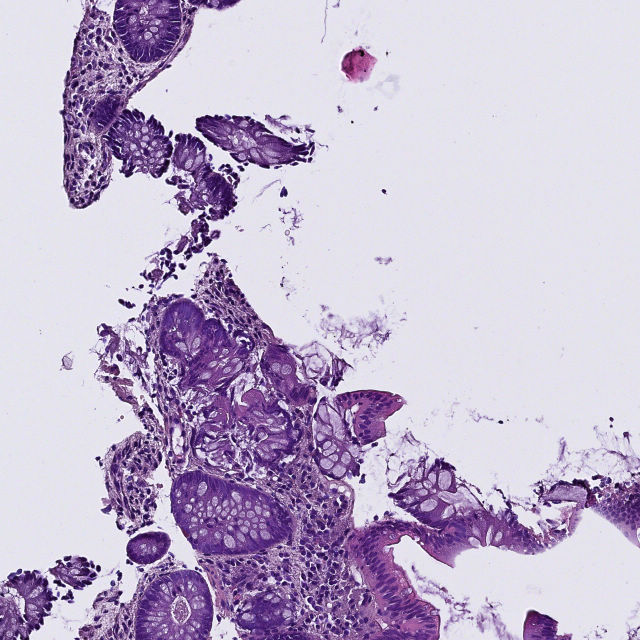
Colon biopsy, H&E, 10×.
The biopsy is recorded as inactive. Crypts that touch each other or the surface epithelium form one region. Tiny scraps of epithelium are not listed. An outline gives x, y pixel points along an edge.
Epithelium:
90,116 91,125 127,168 158,177 171,166 193,180 189,184 180,178 174,196 182,214 201,212 191,224 192,236 183,236 177,246 187,259 220,236 218,230 210,231 209,222 224,219 235,205 232,186 215,170 205,140 239,162 263,168 305,161 299,156 314,149 311,142 308,147 294,145 248,116 203,117 196,125 201,137 166,133 155,118 128,110 126,102 115,95 100,101
117,0 114,28 129,56 145,65 165,58 182,31 180,1
168,307 158,340 180,368 180,393 196,408 190,447 203,466 268,477 292,454 301,434 285,407 307,407 316,423 313,460 323,475 343,483 359,469 352,448 383,438 386,420 401,408 397,395 373,389 342,393 330,402 299,377 285,345 258,347 248,333 228,331 188,299
336,356 332,358 332,366 326,367 324,376 321,377 319,381 320,384 331,391 335,390 339,382 343,380 342,375 346,367 351,366 343,359 338,358
170,490 177,525 204,555 262,552 288,539 297,527 288,509 266,492 201,471 182,474
344,556 373,593 385,624 363,639 439,639 439,613 395,561 394,546 403,537 417,540 444,564 465,550 488,546 540,554 570,536 582,510 591,508 639,548 639,484 619,493 598,495 591,490 574,507 567,529 539,535 510,512 494,513 470,502 458,505 449,500 448,495 458,492 458,479 450,464 437,460 414,473 396,494 398,506 422,524 395,519 356,530 346,542
38,570 13,571 0,586 0,639 30,639 32,632 38,631 51,614 59,596
50,570 56,586 71,587 80,591 97,579 102,568 83,556 68,555 58,560
165,533 148,531 134,537 126,548 129,558 140,565 148,565 160,560 167,553 171,544
205,579 192,570 178,570 154,581 138,602 136,639 207,639 215,610
235,615 236,625 248,634 244,639 321,639 287,629 296,617 296,603 273,589 246,599
527,614 523,639 571,639 558,632 557,622 550,616 537,610
Epithelium makes up about 45% of the tissue, in 12 regions, 6 cut by the border.